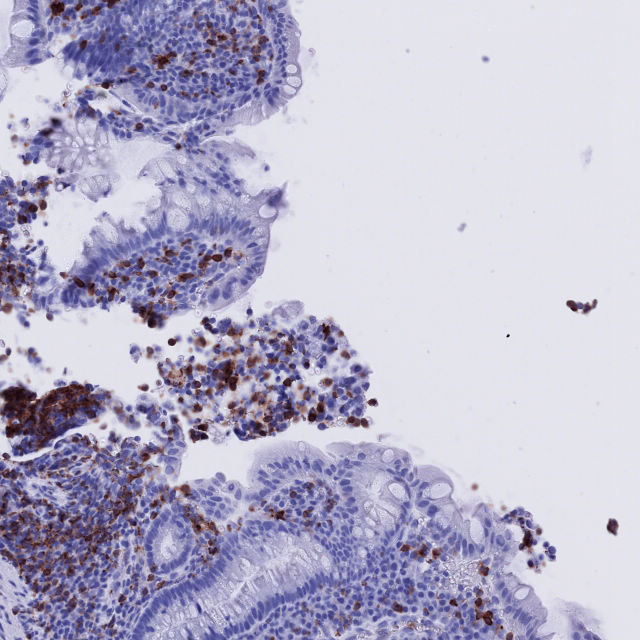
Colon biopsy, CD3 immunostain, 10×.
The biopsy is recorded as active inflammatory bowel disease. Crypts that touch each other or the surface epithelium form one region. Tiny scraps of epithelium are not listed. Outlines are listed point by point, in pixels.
Epithelium:
42,0 14,0 12,23 26,19 32,22 34,28 31,35 23,40 14,35 11,37 11,47 0,59 0,70 19,67 28,69 49,57 49,37 44,24
288,0 241,0 258,10 269,27 276,51 273,79 263,91 221,103 187,105 154,92 141,79 135,64 139,46 165,33 201,0 130,0 115,9 96,31 61,50 63,65 71,67 78,78 104,83 145,113 167,123 159,129 145,125 122,129 90,105 95,92 84,88 75,103 66,106 67,116 52,118 27,145 27,162 44,161 57,172 56,191 79,190 92,200 112,191 107,174 81,177 73,172 84,164 111,169 98,153 108,143 110,132 125,141 151,136 171,145 173,153 156,158 149,166 149,176 161,195 160,204 149,206 140,219 143,231 127,227 121,220 112,225 117,234 112,239 96,227 90,232 92,241 83,244 83,260 59,273 49,261 48,251 42,252 39,275 30,293 35,310 57,313 59,306 93,308 90,289 100,272 165,237 223,240 237,249 239,269 206,295 202,307 219,311 248,293 264,272 271,226 280,216 282,197 271,190 249,193 245,181 231,166 235,158 254,159 255,152 220,137 231,135 238,125 251,125 254,118 260,122 268,119 303,85 301,32
128,638 229,639 281,606 361,580 391,550 416,505 428,518 427,534 435,545 437,561 463,560 467,565 479,562 486,566 505,614 523,639 551,639 538,633 547,611 532,587 503,570 506,559 519,549 514,533 477,506 472,515 483,528 477,544 470,536 470,522 462,517 470,509 465,505 458,508 449,495 438,499 430,495 433,485 450,481 434,466 414,465 403,450 371,442 335,443 333,462 303,442 295,448 271,451 251,471 255,485 249,491 237,482 227,482 222,474 184,485 175,503 153,522 144,541 145,561 157,575 187,562 195,526 221,522 241,502 266,500 294,479 322,477 337,484 342,495 338,525 327,536 308,525 252,518 238,523 224,534 214,558 200,574 159,595; excluding 259,566 260,569 252,581 252,585 255,592 254,593 251,592 246,586 244,586 241,589 241,592 232,602 230,602 229,601 229,592 231,590 230,583 232,582 235,584 240,582 245,575 245,573 242,569 242,560 246,559 252,565; excluding 291,537 293,540 293,544 303,549 311,561 308,562 301,555 294,553 291,556 291,561 286,565 286,568 284,570 279,570 274,578 278,584 275,586 272,583 268,570 263,566 263,563 270,557 265,549 265,546 267,545 271,549 279,552 283,549 288,539; excluding 380,473 388,479 381,492 380,498 390,503 398,511 398,514 394,517 394,521 389,521 385,525 382,524 381,520 378,517 374,517 371,514 373,502 369,498 367,493 361,489 362,484 366,487 370,487 375,477
174,424 167,431 169,446 165,453 164,472 174,480 177,480 181,472 182,458 188,446 183,428 178,424
566,612 570,631 570,639 602,639 597,634 588,629 587,623 580,618 580,611 578,607 573,606
Epithelium makes up about 35% of the tissue, in 5 regions, 4 cut by the border.